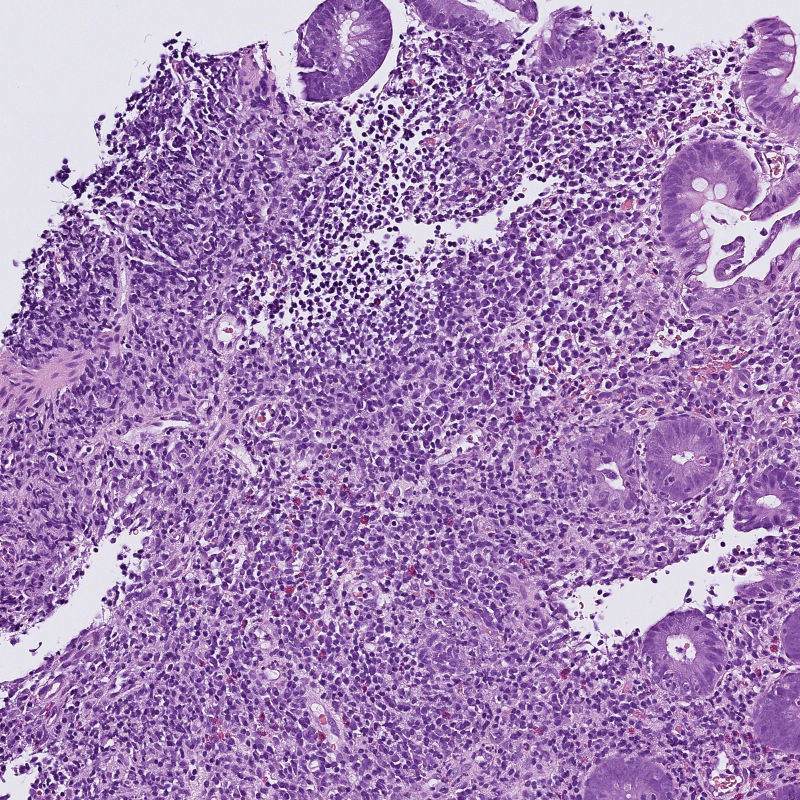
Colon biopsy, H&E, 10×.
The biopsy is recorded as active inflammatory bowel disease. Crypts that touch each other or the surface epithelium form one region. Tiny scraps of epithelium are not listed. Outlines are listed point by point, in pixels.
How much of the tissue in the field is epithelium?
About 10%.
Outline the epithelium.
380,0 326,0 297,28 295,65 309,100 348,97 382,66 392,44 393,24
410,0 423,21 436,29 459,33 491,53 515,43 504,23 458,0
492,0 508,11 515,13 523,22 533,24 538,21 539,9 535,0
573,10 560,11 544,30 537,52 540,69 573,68 594,59 599,48 598,36 581,22 581,15
765,17 756,23 759,40 741,75 742,91 766,126 799,148 799,99 794,101 799,92 785,90 796,62 795,35 778,17
799,158 760,201 762,189 752,163 732,141 700,139 671,162 662,178 662,226 681,263 687,287 684,300 692,314 716,316 768,290 778,267 774,263 762,279 745,277 726,287 707,288 698,278 706,271 712,246 702,207 711,201 745,212 758,222 772,217 799,197
742,236 738,236 732,242 721,247 727,256 717,263 713,271 713,274 718,281 724,282 730,280 746,269 747,267 742,261 745,251 745,239
799,210 794,213 791,213 777,220 773,224 770,229 768,237 756,252 755,255 756,258 758,259 761,258 769,250 772,244 785,226 790,226 791,227 799,226
600,428 588,437 580,452 592,486 592,497 606,512 629,511 637,503 640,491 635,444 621,429
696,417 673,418 662,423 645,445 650,484 658,493 676,501 687,499 708,486 721,469 725,456 718,433 709,423
790,472 783,468 769,468 746,488 735,505 737,529 770,531 798,522 799,484
689,608 674,611 652,626 642,650 660,682 694,700 713,690 727,652 710,619
793,565 787,562 777,562 760,580 742,585 739,591 745,598 762,599 789,589 795,577
799,608 788,618 785,623 782,636 782,641 787,655 795,662 799,663
584,790 584,799 676,799 670,775 641,758 613,757 591,773
799,672 781,678 757,701 753,711 754,729 761,742 787,753 799,753
799,783 786,785 753,799 799,799